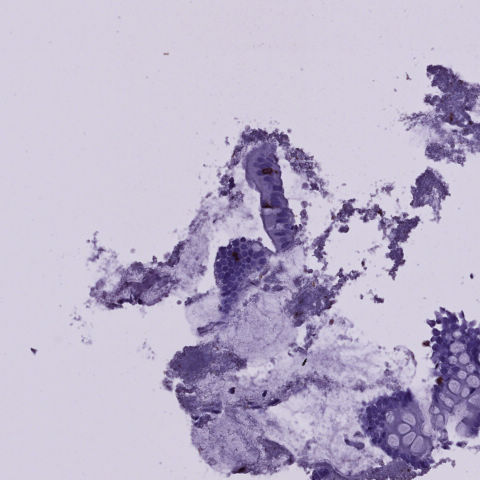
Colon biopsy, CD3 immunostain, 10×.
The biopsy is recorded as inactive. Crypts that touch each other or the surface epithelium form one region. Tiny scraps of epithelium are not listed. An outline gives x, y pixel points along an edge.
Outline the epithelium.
262,142 248,153 244,170 247,181 258,195 259,214 273,247 268,247 259,238 242,236 219,249 215,278 219,314 225,320 231,319 240,308 252,278 265,268 272,257 287,254 296,244 297,227 285,196 279,158 274,146
466,320 440,314 429,325 439,372 427,407 410,391 395,389 372,400 360,416 366,437 395,466 433,464 436,450 453,446 450,426 461,438 479,433 479,335
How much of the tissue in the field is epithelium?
About 20%.